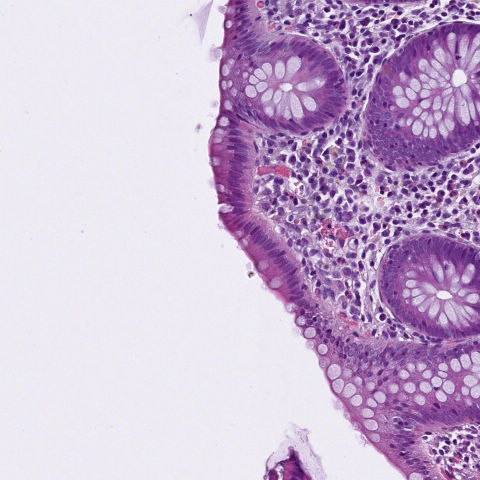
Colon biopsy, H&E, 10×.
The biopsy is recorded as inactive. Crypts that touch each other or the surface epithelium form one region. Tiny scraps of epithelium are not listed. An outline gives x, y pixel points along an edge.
Epithelium makes up about 55% of the tissue, in 4 regions, 4 cut by the border.
Epithelium:
229,0 219,113 208,143 219,217 293,316 331,393 368,442 406,479 444,479 426,453 424,435 479,424 479,341 455,347 385,343 319,305 292,251 255,210 256,128 299,135 330,124 346,106 348,86 338,63 317,43 272,32 258,0
479,25 455,22 416,37 376,77 364,144 390,170 431,165 479,140
389,251 378,272 379,291 399,320 448,341 479,334 479,248 423,234
279,463 281,479 312,479 299,455 295,451 292,451